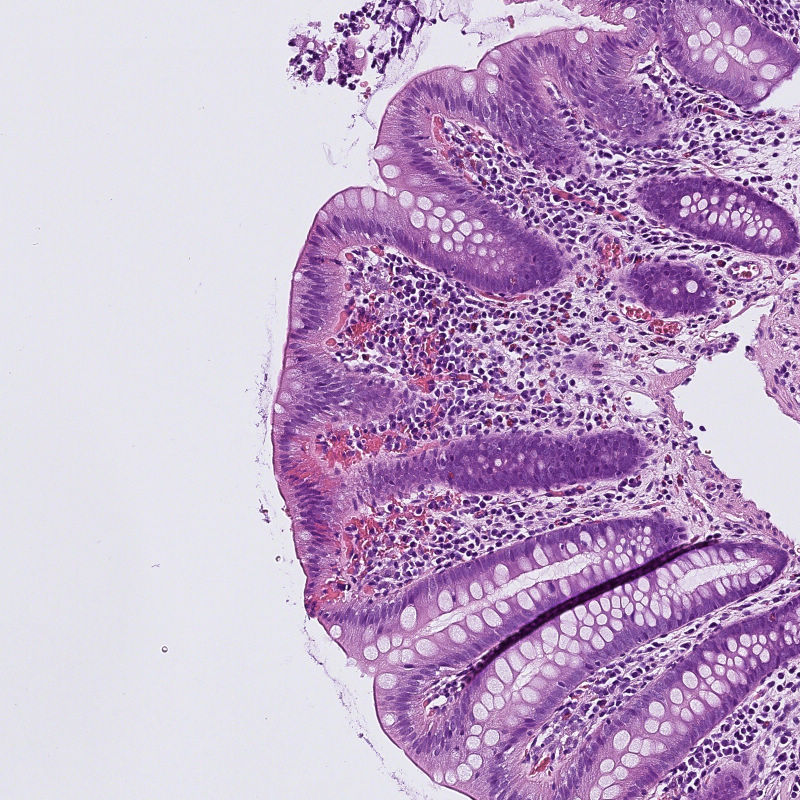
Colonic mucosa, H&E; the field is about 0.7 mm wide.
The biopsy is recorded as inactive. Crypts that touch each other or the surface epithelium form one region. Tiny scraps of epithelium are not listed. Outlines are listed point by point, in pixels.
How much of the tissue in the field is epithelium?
About 50%.
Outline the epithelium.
(733, 0) (560, 0) (623, 27) (526, 34) (493, 47) (473, 69) (416, 76) (389, 103) (378, 131) (386, 190) (353, 186) (315, 216) (293, 271) (272, 462) (305, 576) (304, 607) (372, 671) (377, 718) (390, 740) (432, 780) (474, 799) (645, 799) (765, 677) (799, 659) (799, 594) (697, 646) (549, 779) (530, 779) (522, 748) (576, 687) (621, 654) (766, 589) (788, 556) (760, 540) (688, 544) (685, 527) (656, 512) (541, 534) (378, 603) (338, 600) (338, 535) (361, 508) (434, 486) (505, 494) (612, 481) (648, 450) (618, 430) (514, 432) (370, 463) (350, 482) (329, 474) (315, 458) (317, 434) (342, 414) (367, 414) (394, 397) (324, 349) (342, 303) (341, 254) (393, 247) (487, 294) (553, 287) (565, 272) (556, 248) (439, 161) (434, 117) (481, 127) (539, 164) (567, 167) (578, 155) (559, 140) (546, 86) (568, 89) (616, 137) (647, 140) (662, 120) (631, 71) (651, 50) (698, 86) (756, 107) (797, 71) (799, 52); excluding (488, 650) (488, 655) (468, 677) (459, 701) (444, 717) (430, 718) (424, 711) (424, 699) (431, 683) (444, 679); excluding (739, 568) (738, 573) (728, 573) (724, 576) (700, 584) (692, 591) (682, 591) (679, 584) (679, 580) (692, 570) (727, 564) (735, 564); excluding (589, 560) (589, 562) (583, 568) (573, 574) (565, 575) (557, 579) (538, 581) (535, 584) (527, 588) (521, 589) (510, 596) (503, 597) (497, 600) (490, 599) (490, 597) (494, 593) (501, 590) (521, 575) (565, 562) (570, 559) (573, 559) (578, 555) (582, 555)
(639, 190) (649, 214) (699, 239) (773, 258) (788, 257) (799, 247) (799, 227) (791, 214) (750, 187) (700, 176) (654, 178)
(621, 277) (622, 285) (639, 302) (669, 317) (705, 314) (716, 298) (712, 283) (686, 264) (639, 265)
(747, 784) (744, 776) (738, 769) (727, 769) (720, 773) (701, 793) (690, 799) (742, 799) (746, 793)